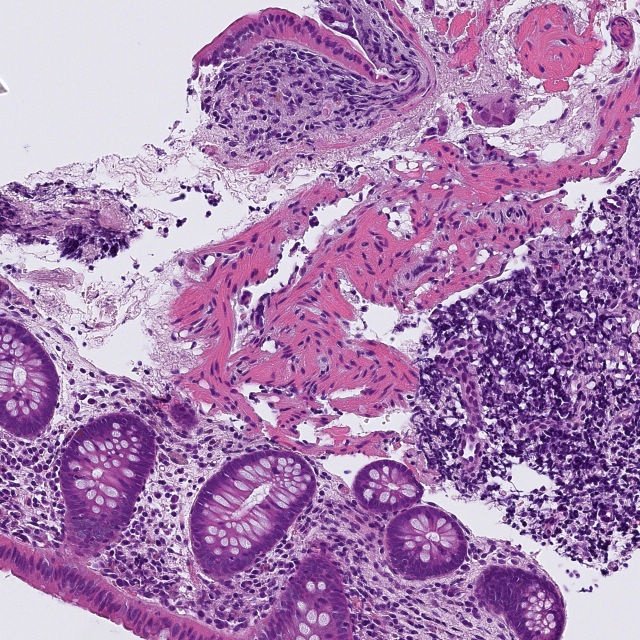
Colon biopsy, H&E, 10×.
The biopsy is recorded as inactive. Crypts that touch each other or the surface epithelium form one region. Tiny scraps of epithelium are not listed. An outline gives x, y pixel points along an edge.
Epithelium:
376,74 374,67 348,39 334,34 333,31 336,30 355,39 358,38 355,17 345,0 330,0 329,6 319,12 323,23 320,26 312,18 300,17 280,8 268,8 257,14 245,15 192,58 194,72 191,78 194,80 202,66 211,64 217,67 224,62 245,56 266,41 289,41 303,45 375,79
0,318 0,424 30,439 52,420 60,379 37,339 21,324
0,534 0,570 143,639 354,639 340,569 323,554 302,563 275,608 244,634 215,631 128,596 84,565 130,522 154,467 155,436 131,414 93,420 63,452 59,474 69,554
173,400 169,404 167,411 172,421 186,431 192,431 195,429 199,423 199,417 195,408 185,399
300,455 284,449 254,451 227,463 205,484 192,507 189,529 196,560 206,574 218,579 237,574 285,536 317,489 316,477
412,469 391,459 372,462 358,473 353,493 366,510 376,514 395,512 416,503 424,493
391,522 386,534 389,561 409,580 449,575 466,558 468,541 461,526 441,509 418,506
480,575 477,598 520,639 561,639 566,609 563,597 548,579 509,566 491,566
Epithelium makes up about 15% of the tissue, in 8 regions, 4 cut by the border.